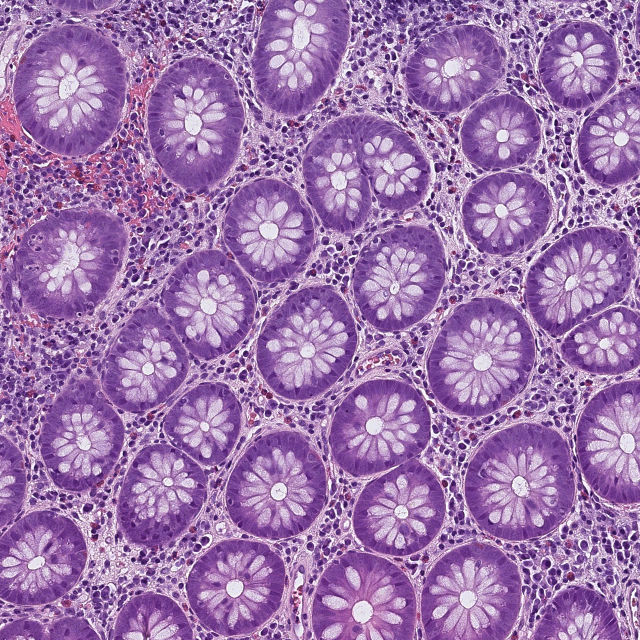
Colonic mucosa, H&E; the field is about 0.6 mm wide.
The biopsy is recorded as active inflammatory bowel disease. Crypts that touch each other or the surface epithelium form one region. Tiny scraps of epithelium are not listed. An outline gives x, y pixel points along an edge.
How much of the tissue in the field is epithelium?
About 60%.
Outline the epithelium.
61,26 26,51 16,70 14,104 19,121 38,143 58,154 84,157 99,149 118,125 127,67 105,37 83,26
49,0 64,10 84,14 102,10 118,0
187,58 169,69 153,90 147,127 165,172 197,190 220,181 232,168 245,112 226,70 208,59
346,0 270,0 252,63 256,90 270,109 287,117 301,114 335,80 350,35
370,114 340,118 305,152 310,202 327,227 343,234 367,220 374,196 400,212 421,201 430,185 431,168 417,143
494,37 466,25 446,29 420,45 403,69 410,97 439,114 465,109 502,75 503,53
509,94 486,100 463,125 463,152 480,168 520,165 538,150 542,134 536,114 526,102
594,23 574,23 556,30 545,41 539,59 540,78 550,96 570,110 599,101 621,65 612,37
639,85 612,97 579,134 580,163 602,186 622,184 639,174
122,224 87,209 57,212 22,237 3,278 8,308 18,311 25,304 38,314 68,320 93,310 122,266 128,240; excluding 74,245 77,248 79,259 78,264 73,269 67,270 62,279 59,281 50,273 63,261 66,250 71,245
217,250 190,256 169,278 164,308 140,308 107,355 103,382 122,409 140,413 164,402 187,376 187,349 212,360 232,351 248,334 256,308 252,288 235,263
263,179 245,187 233,200 223,236 252,276 266,283 280,282 303,270 315,249 316,232 298,192 281,181
426,227 400,226 383,234 356,265 354,298 364,318 380,330 404,330 435,306 446,279 446,256 437,234
521,173 491,175 465,197 462,225 484,253 511,255 534,243 548,225 551,196 544,185
590,227 567,235 533,265 525,300 542,328 568,333 561,349 570,364 617,375 639,365 639,315 611,307 630,287 635,254 626,235
91,380 75,382 56,400 43,421 39,440 54,482 79,493 104,482 125,440 123,422
227,386 206,383 187,393 165,420 173,445 145,448 130,467 117,507 118,524 130,542 157,549 177,538 199,513 208,494 201,465 221,462 230,454 243,422 242,409
327,285 307,287 290,297 272,315 257,342 259,371 284,398 302,401 323,393 353,359 359,340 344,300
375,379 359,386 342,403 329,439 333,459 349,474 363,477 385,472 360,496 354,529 373,550 403,557 437,536 446,517 446,501 436,475 421,462 431,435 431,415 423,398 405,382
498,298 483,297 458,308 428,358 435,396 461,416 481,416 507,404 526,386 534,365 536,345 528,323 516,308
639,380 599,393 583,412 576,432 577,456 587,482 620,506 639,503
65,517 37,511 0,539 0,597 19,606 38,606 74,586 88,550 79,528
0,435 0,529 20,510 27,494 23,457 15,445
295,431 273,432 258,440 230,477 228,513 246,532 266,539 291,539 313,525 327,502 326,470 315,449
534,423 512,426 488,440 465,480 467,505 479,526 508,541 550,532 575,500 565,441
99,638 87,622 75,617 63,618 49,624 41,624 28,619 19,619 0,631 0,639
114,631 114,639 194,639 191,626 177,604 164,595 153,593 131,601 120,614
263,543 223,541 197,562 188,578 187,591 204,626 225,636 245,635 276,612 287,580 286,570 278,555
324,573 312,605 316,639 412,639 416,594 397,566 350,552
515,564 486,543 447,554 430,572 422,592 426,638 505,639 521,607 522,582
533,639 623,639 623,632 602,595 573,587 560,593 545,609